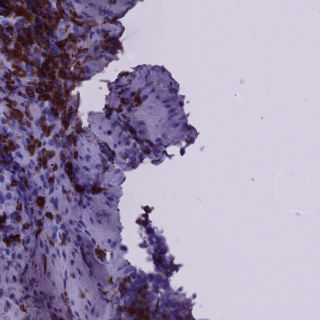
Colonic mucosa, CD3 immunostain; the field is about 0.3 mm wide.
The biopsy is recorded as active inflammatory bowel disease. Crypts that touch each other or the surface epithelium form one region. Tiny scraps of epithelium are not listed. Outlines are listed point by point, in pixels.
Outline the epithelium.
There is no epithelium in this field.